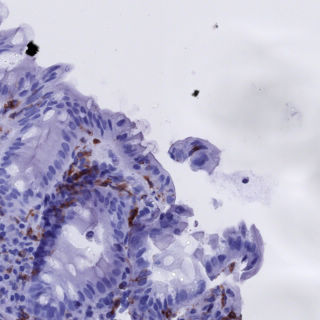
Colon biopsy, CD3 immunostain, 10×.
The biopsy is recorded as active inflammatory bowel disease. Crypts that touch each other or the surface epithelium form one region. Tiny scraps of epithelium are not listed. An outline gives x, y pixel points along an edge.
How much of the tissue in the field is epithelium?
About 70%.
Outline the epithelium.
(0, 1) (0, 104) (13, 131) (0, 159) (0, 220) (38, 200) (75, 147) (92, 139) (115, 146) (164, 208) (155, 220) (136, 220) (134, 205) (99, 189) (83, 189) (51, 206) (30, 276) (31, 312) (39, 319) (67, 317) (113, 288) (128, 261) (130, 319) (171, 319) (222, 273) (236, 281) (258, 273) (265, 242) (255, 224) (198, 233) (192, 251) (184, 251) (180, 238) (193, 211) (175, 202) (174, 180) (145, 129) (69, 86) (55, 67) (38, 64) (23, 29) (1, 27)
(169, 147) (168, 157) (175, 163) (187, 163) (193, 172) (211, 174) (221, 162) (219, 149) (210, 141) (197, 136) (188, 136)